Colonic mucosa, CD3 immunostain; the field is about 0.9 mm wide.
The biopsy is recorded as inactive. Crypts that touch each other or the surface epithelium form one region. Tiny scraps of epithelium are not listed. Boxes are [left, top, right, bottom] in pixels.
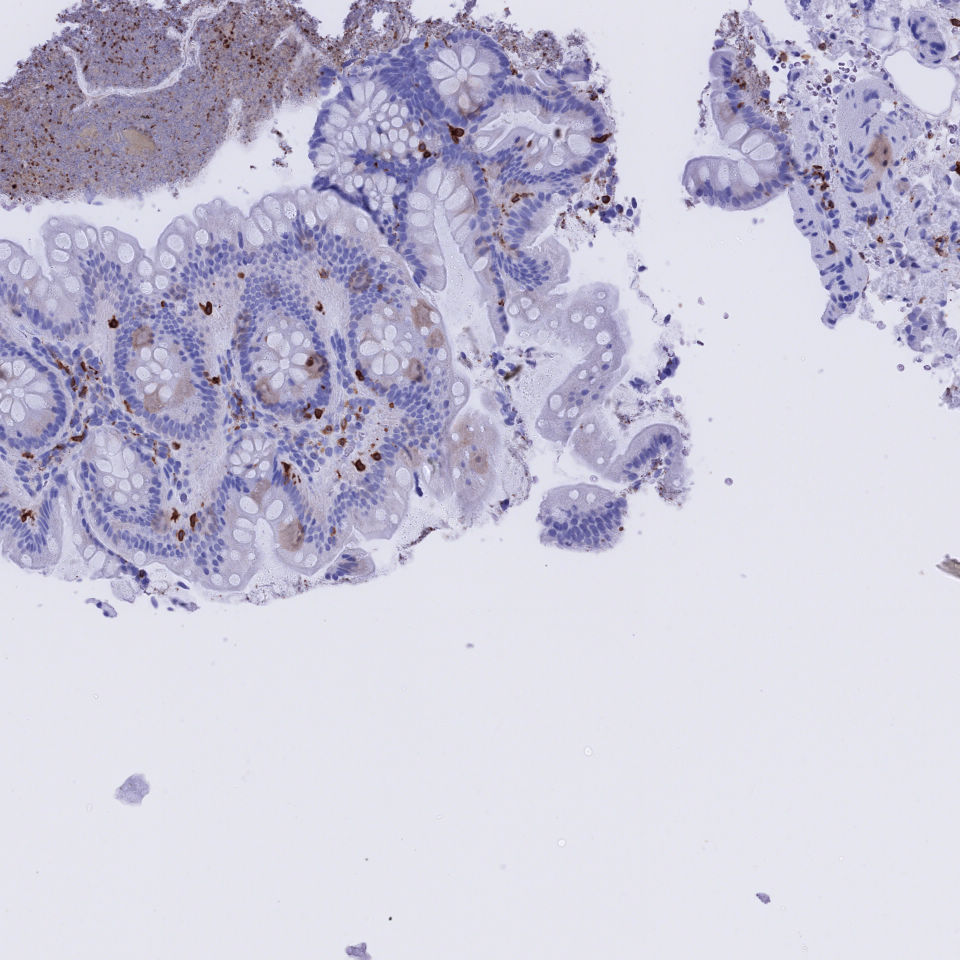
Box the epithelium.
[0, 27, 690, 599]
[682, 49, 795, 210]
[539, 483, 629, 552]
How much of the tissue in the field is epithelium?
About 55%.